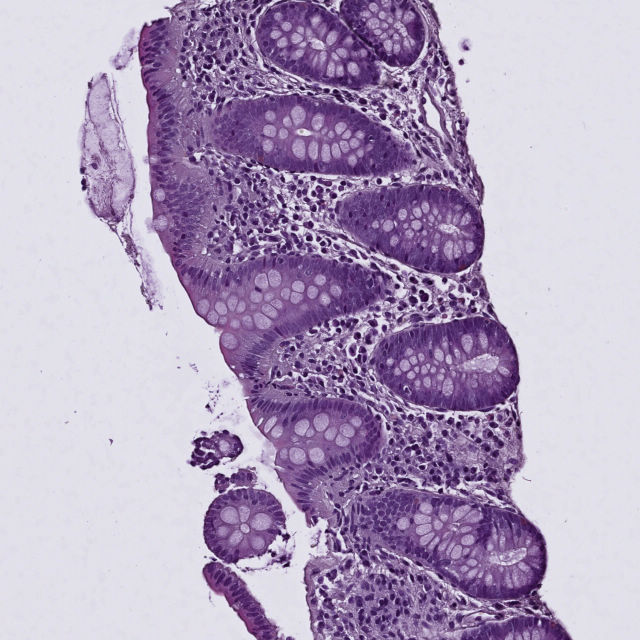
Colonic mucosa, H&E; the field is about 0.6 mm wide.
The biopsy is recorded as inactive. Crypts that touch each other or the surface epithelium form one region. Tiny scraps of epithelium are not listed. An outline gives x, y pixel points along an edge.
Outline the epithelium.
(159, 18) (144, 26) (138, 42) (148, 107) (149, 226) (196, 314) (219, 332) (221, 353) (254, 424) (275, 450) (288, 495) (308, 522) (331, 518) (325, 486) (380, 451) (383, 427) (356, 402) (284, 396) (273, 387) (271, 360) (283, 340) (371, 307) (384, 296) (387, 276) (301, 254) (232, 265) (206, 253) (212, 190) (186, 156) (195, 146) (212, 145) (281, 171) (352, 178) (407, 170) (415, 156) (387, 130) (333, 101) (291, 94) (207, 108) (178, 74) (177, 24)
(424, 21) (411, 0) (346, 0) (341, 19) (318, 5) (288, 1) (262, 16) (256, 39) (262, 55) (285, 71) (361, 89) (378, 81) (383, 64) (402, 68) (418, 59)
(338, 207) (339, 224) (384, 256) (429, 274) (447, 276) (465, 270) (480, 258) (485, 246) (480, 212) (466, 195) (450, 187) (416, 184) (360, 191)
(520, 359) (500, 323) (472, 317) (397, 332) (379, 343) (370, 362) (379, 380) (404, 401) (475, 412) (503, 403) (516, 390)
(243, 442) (226, 429) (215, 431) (211, 436) (201, 436) (193, 442) (190, 464) (207, 471) (218, 467) (223, 460) (233, 462) (243, 453)
(218, 473) (214, 488) (219, 495) (209, 507) (203, 527) (204, 540) (218, 560) (209, 562) (202, 575) (208, 576) (208, 586) (227, 602) (255, 639) (285, 639) (244, 580) (229, 567) (264, 555) (285, 527) (285, 513) (272, 494) (255, 488) (256, 476) (250, 469) (241, 468) (229, 477)
(348, 510) (354, 532) (479, 600) (522, 598) (541, 585) (548, 567) (547, 544) (530, 521) (472, 499) (391, 489)
(572, 638) (560, 624) (551, 619) (540, 616) (519, 616) (502, 623) (486, 624) (466, 632) (461, 639)
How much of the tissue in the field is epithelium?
About 50%.